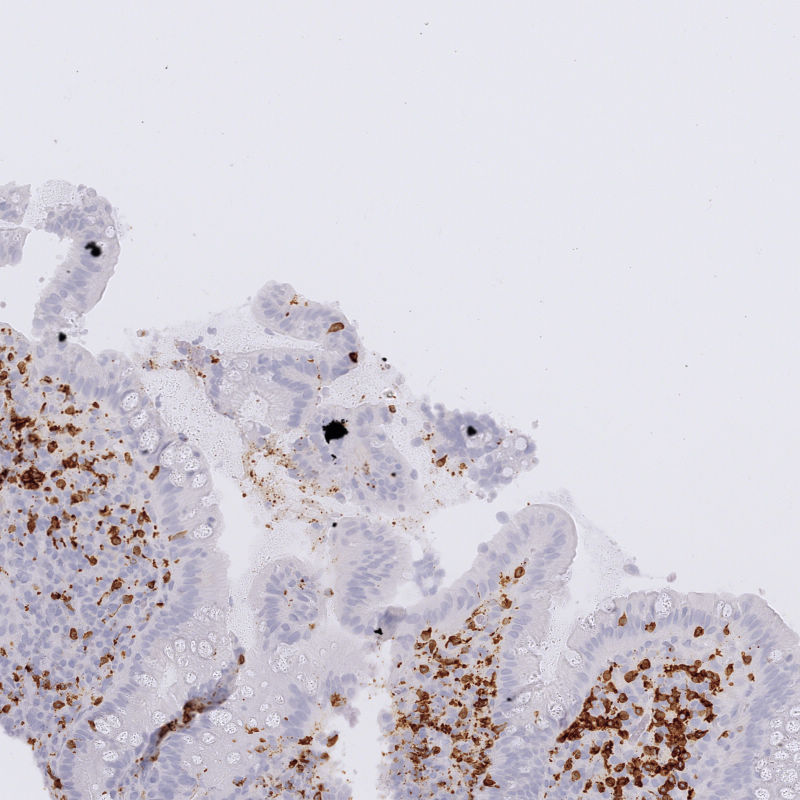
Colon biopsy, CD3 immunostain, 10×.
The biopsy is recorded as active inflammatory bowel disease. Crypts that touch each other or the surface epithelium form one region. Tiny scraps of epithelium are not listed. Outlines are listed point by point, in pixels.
Epithelium makes up about 55% of the tissue, in 5 regions, 3 cut by the border.
Epithelium:
29,184 17,186 10,182 0,185 0,221 5,224 0,226 0,267 16,265 22,258 22,248 29,230 20,224 25,212 31,208
40,198 48,215 36,228 73,241 63,270 35,309 31,332 40,340 31,355 62,390 117,417 159,503 158,528 178,573 174,598 139,637 112,694 67,737 57,768 64,799 115,799 118,784 158,730 191,713 194,721 159,747 159,778 145,799 239,799 303,742 318,713 368,686 377,664 367,657 387,641 386,688 403,695 421,635 498,593 535,532 545,542 527,562 519,603 498,648 490,715 495,755 478,799 542,799 553,744 581,712 607,650 672,629 711,637 731,650 741,640 757,656 761,692 736,742 736,759 700,799 799,799 799,636 752,593 683,594 665,587 606,595 553,637 552,612 570,599 577,535 569,517 545,503 512,519 498,512 502,530 478,546 472,567 441,592 446,572 427,549 410,560 394,524 371,518 383,510 403,513 416,499 418,471 387,431 397,408 383,402 327,406 318,399 322,386 357,368 363,347 343,314 302,301 288,283 266,284 252,315 265,334 318,342 314,349 198,345 201,336 176,347 203,375 206,402 238,430 243,465 301,430 289,452 290,476 362,507 363,514 345,517 321,538 342,577 337,619 363,642 352,647 318,635 323,573 296,556 261,560 234,595 229,560 217,547 222,514 202,453 193,445 183,452 189,438 161,417 162,395 151,400 137,363 112,349 93,356 69,341 81,333 78,322 101,299 118,261 115,210 83,184 56,182; excluding 425,600 423,604 412,609 390,605 385,608 376,607 378,603 384,600 385,590 403,581 406,578 407,574 410,575 411,581 419,590
418,409 424,418 423,427 410,441 411,447 419,448 430,443 437,459 467,475 481,488 491,490 507,485 522,470 530,470 533,466 536,446 531,439 514,428 498,425 488,413 479,415 469,410 462,413 457,408 447,410 439,402 432,406 425,401
385,708 379,711 377,715 377,724 380,735 383,738 388,738 395,728 395,720 392,710
324,778 323,799 351,799 351,792 342,780 334,775 328,775